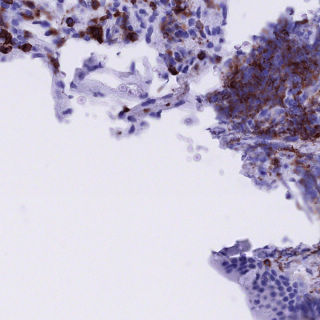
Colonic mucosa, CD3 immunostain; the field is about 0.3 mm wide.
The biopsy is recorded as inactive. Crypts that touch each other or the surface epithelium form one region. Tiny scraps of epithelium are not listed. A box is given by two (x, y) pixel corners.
Epithelium makes up about 10% of the tissue, in 1 region, 1 cut by the border.
Epithelium:
(207, 237)-(319, 319)